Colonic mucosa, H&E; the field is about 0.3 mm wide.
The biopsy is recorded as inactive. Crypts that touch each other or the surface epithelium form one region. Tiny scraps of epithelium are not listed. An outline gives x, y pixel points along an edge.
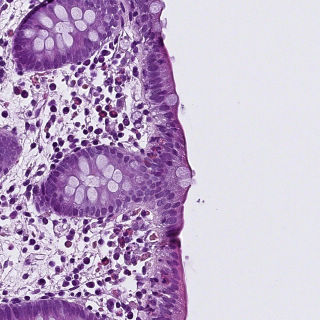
Epithelium:
(12, 54) (20, 67) (38, 73) (88, 58) (121, 26) (117, 0) (45, 0) (16, 29)
(126, 0) (143, 48) (142, 90) (153, 124) (148, 147) (143, 153) (110, 145) (80, 149) (53, 168) (33, 190) (32, 200) (41, 211) (75, 219) (112, 218) (135, 207) (148, 209) (154, 217) (157, 243) (154, 298) (147, 319) (187, 319) (189, 300) (180, 234) (194, 172) (178, 115) (180, 98) (164, 42) (161, 16) (166, 6) (162, 0)
(0, 129) (0, 178) (12, 169) (22, 151) (17, 138)
(0, 305) (0, 319) (109, 319) (63, 299)
Epithelium makes up about 45% of the tissue, in 4 regions, 4 cut by the border.